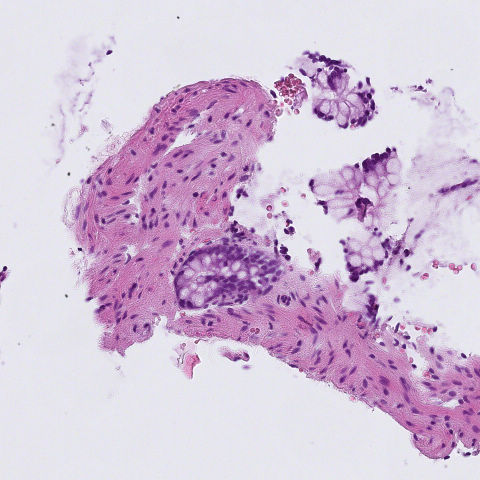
Colon biopsy, H&E, 10×.
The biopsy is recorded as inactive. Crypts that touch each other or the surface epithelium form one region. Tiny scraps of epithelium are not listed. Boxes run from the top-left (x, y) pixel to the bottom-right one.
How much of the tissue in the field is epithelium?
About 15%.
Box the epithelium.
(298, 51) to (379, 130)
(173, 244) to (284, 311)
(307, 147) to (401, 281)